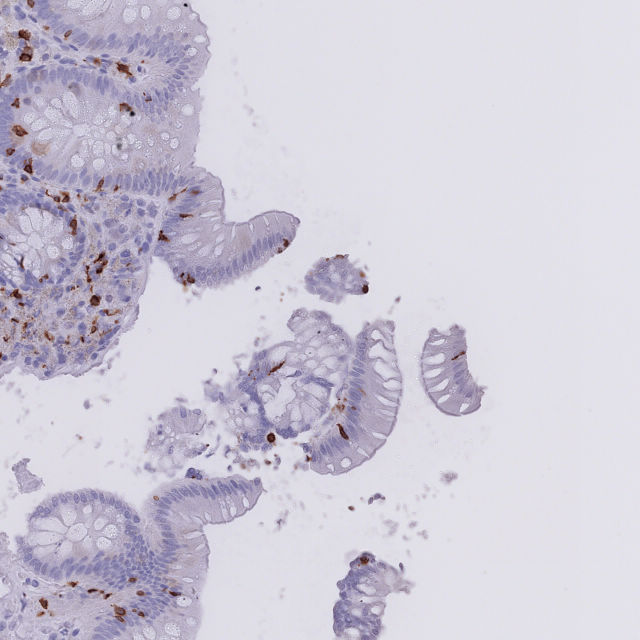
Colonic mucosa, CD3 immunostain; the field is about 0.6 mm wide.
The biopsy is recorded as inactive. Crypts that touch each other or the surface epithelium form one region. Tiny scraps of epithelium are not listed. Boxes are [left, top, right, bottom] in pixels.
Epithelium:
[0, 0, 301, 289]
[0, 185, 88, 306]
[202, 307, 405, 477]
[305, 256, 368, 303]
[418, 327, 483, 418]
[14, 473, 265, 639]
[144, 406, 208, 478]
[332, 554, 400, 639]
Epithelium makes up about 70% of the tissue, in 8 regions, 4 cut by the border.